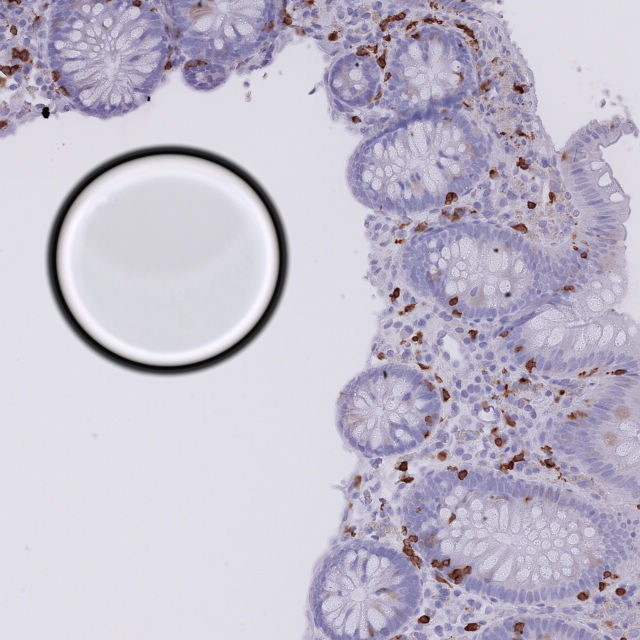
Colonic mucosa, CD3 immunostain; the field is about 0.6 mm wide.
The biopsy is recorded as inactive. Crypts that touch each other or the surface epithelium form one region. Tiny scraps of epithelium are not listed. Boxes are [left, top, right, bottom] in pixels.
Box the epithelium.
[46, 0, 277, 121]
[328, 51, 380, 106]
[346, 26, 493, 218]
[389, 0, 498, 16]
[397, 114, 639, 607]
[336, 362, 444, 458]
[308, 539, 423, 639]
[477, 613, 606, 639]
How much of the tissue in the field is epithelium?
About 60%.